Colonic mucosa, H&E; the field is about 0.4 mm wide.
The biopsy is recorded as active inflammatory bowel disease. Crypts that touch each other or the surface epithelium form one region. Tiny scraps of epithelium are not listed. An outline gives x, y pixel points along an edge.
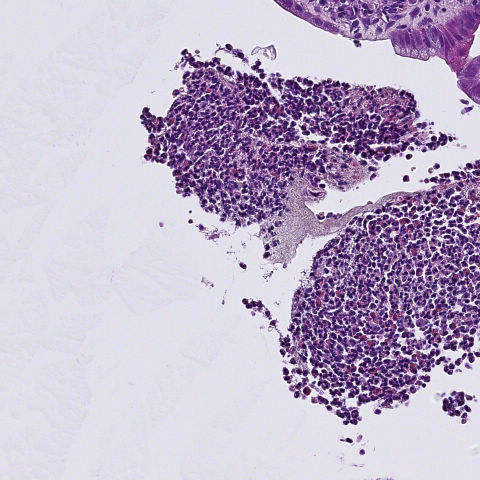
Epithelium:
(271, 0) (295, 17) (323, 30) (335, 33) (339, 29) (336, 24) (326, 21) (311, 13) (296, 0)
(390, 35) (393, 50) (400, 56) (422, 61) (441, 58) (456, 74) (462, 91) (479, 104) (479, 56) (469, 58) (479, 28) (479, 0) (472, 0) (442, 24) (408, 27)
Epithelium makes up about 5% of the tissue, in 2 regions, 2 cut by the border.